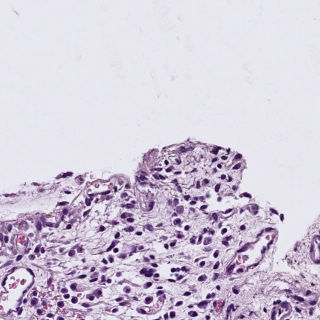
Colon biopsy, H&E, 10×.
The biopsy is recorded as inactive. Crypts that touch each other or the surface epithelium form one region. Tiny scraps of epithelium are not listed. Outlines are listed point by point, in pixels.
There is no epithelium in this field.